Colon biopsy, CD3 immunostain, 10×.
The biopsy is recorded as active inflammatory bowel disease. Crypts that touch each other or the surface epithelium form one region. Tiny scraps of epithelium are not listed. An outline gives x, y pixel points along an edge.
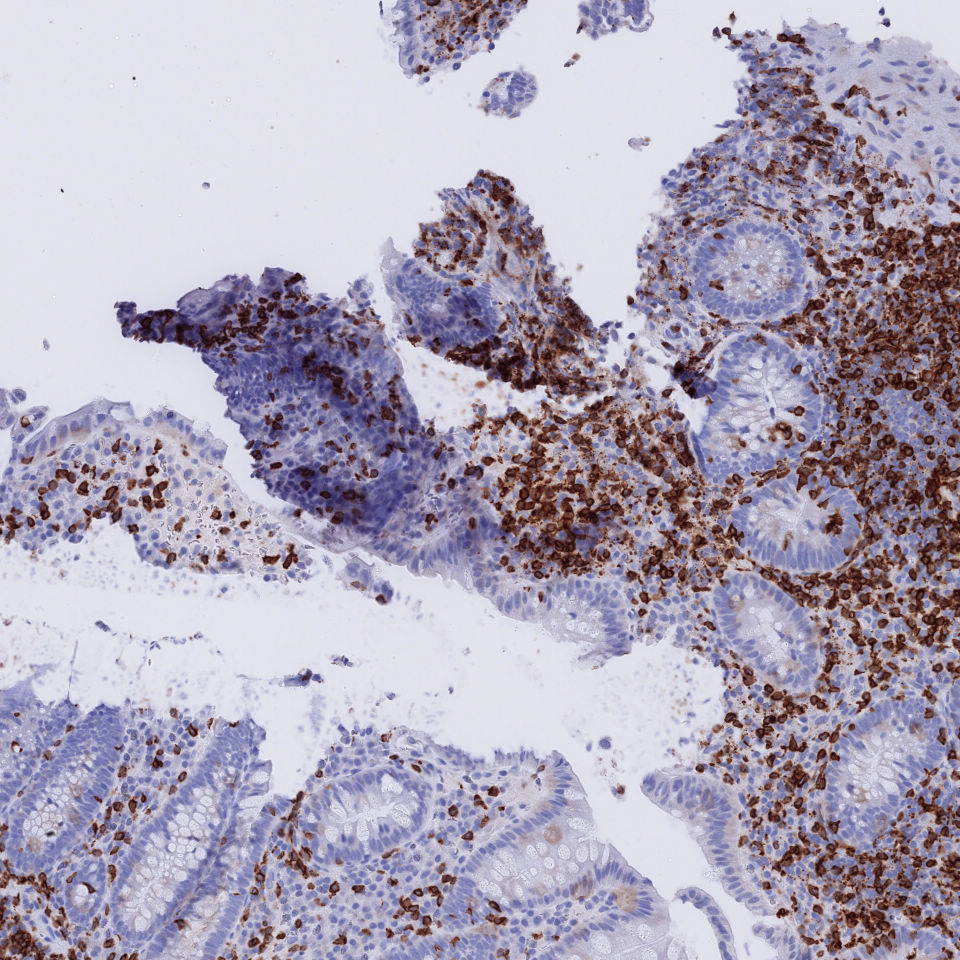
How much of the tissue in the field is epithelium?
About 30%.
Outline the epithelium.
397,0 390,9 390,24 394,29 392,36 397,49 397,61 405,75 413,77 419,73 421,67 419,12 428,0
524,70 501,70 488,81 481,94 482,108 487,114 509,120 519,118 538,95 537,79
577,7 578,31 593,41 622,28 647,30 653,23 646,9 647,0 589,0
382,261 384,289 404,318 403,333 431,353 476,347 502,329 500,300 488,286 454,285 397,250
773,222 749,217 699,245 690,274 705,309 729,320 771,318 798,299 805,262 793,238
319,360 313,353 229,359 217,372 217,390 239,407 258,406 285,394 314,388 320,370
770,335 736,336 720,352 714,374 686,391 704,402 692,451 698,472 713,485 797,462 820,429 823,396 812,372 790,345
0,386 0,432 9,431 6,463 10,466 33,465 68,444 99,433 118,438 130,428 167,438 209,466 222,465 229,445 214,435 210,425 196,428 193,419 166,405 139,418 131,402 100,398 50,418 44,406 18,411 15,408 27,392 23,388
278,511 279,519 306,541 335,555 346,554 342,576 352,589 372,597 380,606 390,605 396,591 390,581 377,574 374,564 360,556 361,551 389,566 405,567 415,577 439,575 444,580 454,580 466,592 473,591 487,599 503,616 540,623 558,643 588,645 589,650 578,657 581,663 595,661 602,667 609,660 632,652 626,605 619,592 604,581 559,577 541,585 515,585 496,574 488,561 488,550 503,541 506,533 491,508 477,498 459,497 456,521 450,530 423,544 336,522 299,508
739,500 729,532 749,557 772,569 828,573 855,554 862,509 844,483 816,469 777,478
723,579 712,599 727,639 777,686 806,686 820,665 818,628 790,595 756,575 737,573
53,661 37,663 29,675 0,694 0,815 79,713 70,698 45,702 34,690 34,683 43,685 47,673 56,670
116,705 101,704 78,724 18,804 4,842 20,872 50,874 110,796 125,730
263,730 248,719 223,721 196,770 119,865 90,859 70,876 70,918 88,923 110,890 119,936 154,940 142,959 216,959 263,871 268,834 293,804 279,793 260,806 246,804 271,789 272,764 260,758
427,783 390,767 331,782 297,821 302,847 324,866 367,862 423,826 431,800
434,747 452,773 530,769 543,778 545,794 458,870 440,911 439,934 408,939 374,959 491,959 501,939 489,923 493,916 551,907 606,887 619,895 616,910 533,959 690,959 687,947 669,934 669,906 653,881 614,845 586,837 595,826 593,810 562,753 540,757 523,746 509,752 497,747 488,761 452,743
921,699 896,696 876,704 833,744 822,788 828,830 838,842 859,843 882,831 915,783 944,757 943,721
959,679 955,682 950,691 949,717 959,741 959,746
641,777 641,792 667,812 679,813 699,830 697,841 707,861 717,871 723,889 737,903 761,918 752,931 777,952 777,959 955,959 951,949 936,934 905,926 888,927 842,953 826,956 789,927 779,923 766,924 764,918 774,917 775,913 751,885 741,863 739,806 732,791 723,784 696,775 656,771
681,890 678,895 678,899 685,904 690,903 694,908 701,911 707,918 717,938 717,945 721,958 739,959 730,921 717,904 714,897 705,890 696,886